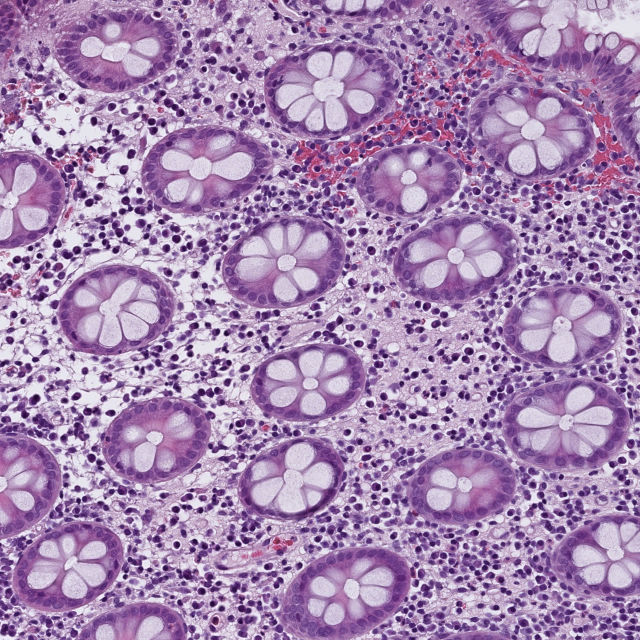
Colonic mucosa, H&E; the field is about 0.6 mm wide.
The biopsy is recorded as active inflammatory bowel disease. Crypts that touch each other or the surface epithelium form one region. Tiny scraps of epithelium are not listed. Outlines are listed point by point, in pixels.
Epithelium makes up about 40% of the tissue, in 23 regions, 8 cut by the border.
Epithelium:
62,0 0,1 0,80 14,57 20,39 43,24
177,36 142,8 90,10 62,27 55,57 81,87 119,94 164,72 175,57
267,147 232,128 184,128 153,147 141,179 166,209 200,215 249,194 273,166; excluding 166,157 168,154 181,154 192,160 207,160 216,165 234,156 245,156 250,162 250,168 247,173 238,178 230,178 214,172 198,178 187,169 170,169 166,165
392,65 359,45 329,43 291,54 266,75 268,108 298,135 322,139 351,134 377,120 393,102 398,83; excluding 347,55 350,63 346,73 340,79 342,91 337,98 344,112 344,122 339,127 331,127 328,106 315,92 315,86 321,79 312,71 311,61 318,56 328,56 333,66 342,55
300,0 335,18 359,22 404,18 424,0
449,0 510,57 587,80 606,100 615,130 639,162 639,43 616,31 589,30 572,17 558,31 556,48 545,53 545,17 554,0
475,104 470,128 478,147 516,178 558,175 580,164 593,146 583,110 556,91 507,82
32,154 8,152 0,155 2,250 22,247 43,237 57,222 64,204 63,184 58,173 46,161
342,240 313,220 272,219 242,235 225,257 223,278 249,305 297,308 335,284 345,256
428,145 396,147 365,163 357,182 365,203 385,214 414,217 452,197 462,180 457,164
516,236 491,219 446,218 411,235 393,251 393,272 414,297 441,304 463,302 507,278 516,263
158,276 120,264 85,273 60,302 61,329 76,348 97,356 114,357 146,345 169,323 176,307 175,296; excluding 134,282 135,287 132,293 124,302 119,305 119,310 115,315 117,325 115,326 112,324 107,324 106,314 101,310 102,304 109,301 115,292 124,283
362,362 351,351 331,344 294,348 268,358 256,369 251,395 271,416 292,422 322,421 341,413 360,396 365,381
625,406 607,386 587,379 557,382 531,390 510,407 504,436 524,461 546,469 584,471 601,465 623,445 629,430
616,304 584,286 547,288 511,311 504,322 504,339 534,363 551,368 584,363 610,350 618,340 622,318; excluding 568,332 574,342 573,354 568,360 555,360 551,356 551,342 557,335 563,332
34,440 0,438 0,539 38,522 57,496 61,472 56,459
201,410 167,398 134,403 104,436 105,457 118,474 144,485 183,474 204,454 211,433
338,455 315,438 285,442 249,464 239,482 239,497 257,515 301,521 337,494 344,477; excluding 306,447 310,451 312,457 310,461 298,471 299,474 306,476 315,468 324,467 329,478 325,486 304,481 298,489 303,505 302,508 299,510 288,511 280,505 280,497 287,485 286,474 291,468 289,464 289,454 298,447
408,492 412,506 423,516 459,525 501,511 514,494 516,479 500,456 456,448 420,468
118,537 101,525 85,522 43,536 17,565 14,582 29,606 45,612 89,604 120,572 124,549
187,631 180,616 167,607 135,603 101,615 78,639 187,639
406,564 381,547 328,554 291,583 281,620 306,639 359,637 389,618 410,586
559,548 554,560 558,573 584,594 639,594 639,517 599,517; excluding 606,526 612,526 616,530 617,544 623,552 623,555 619,559 612,559 609,556 609,548 602,545 602,531